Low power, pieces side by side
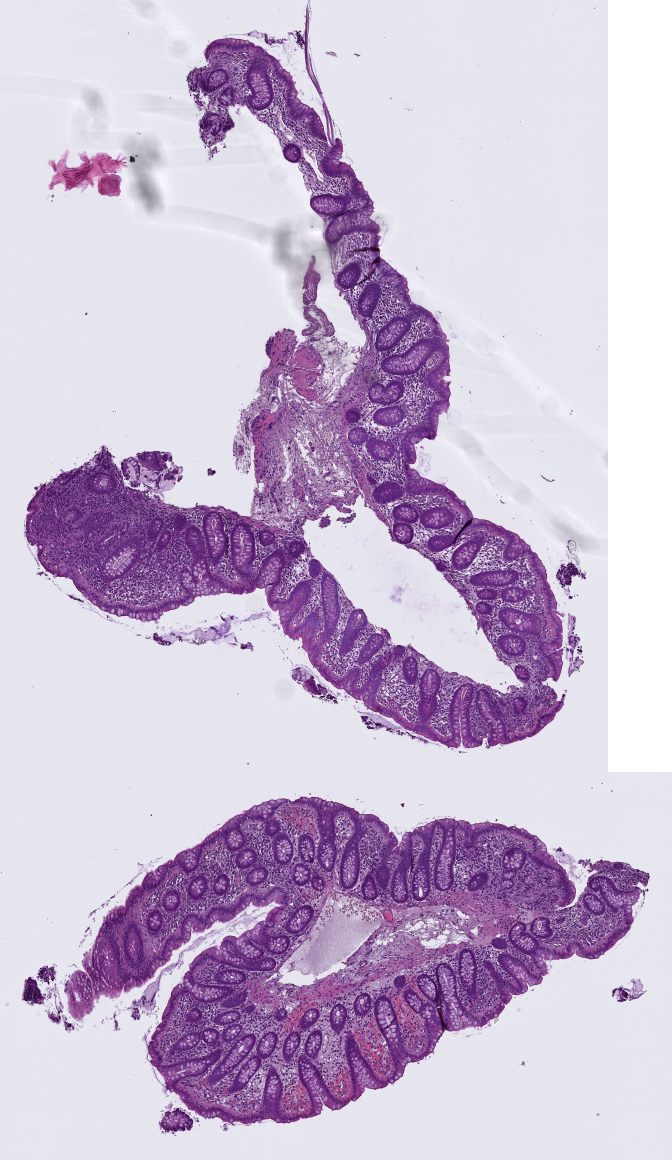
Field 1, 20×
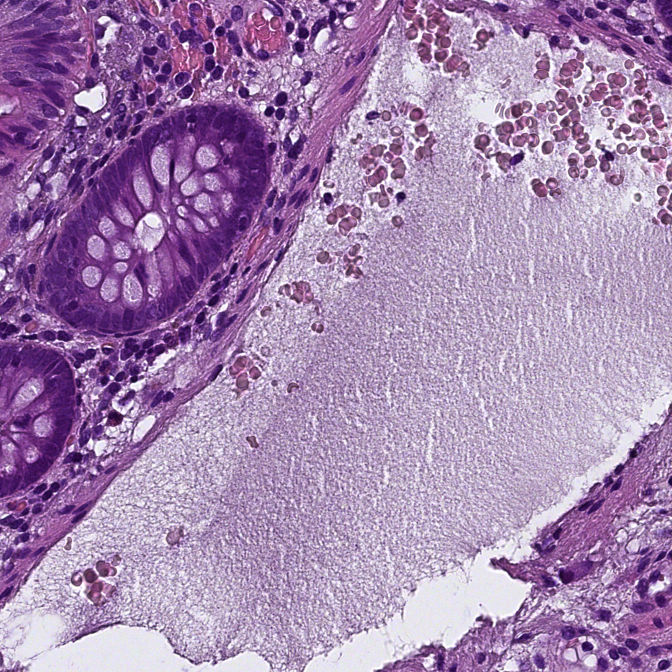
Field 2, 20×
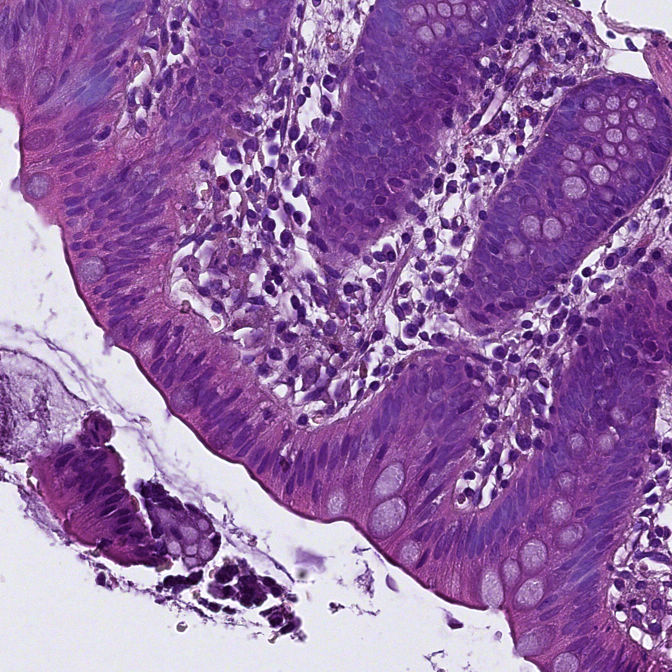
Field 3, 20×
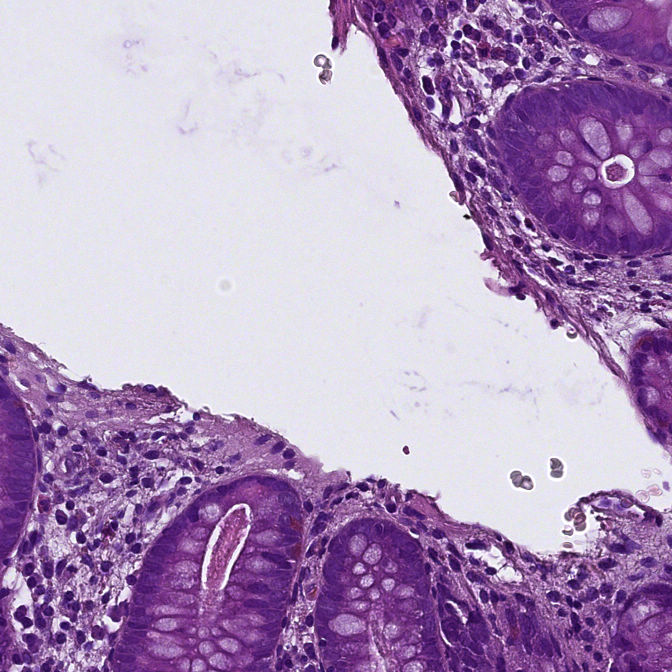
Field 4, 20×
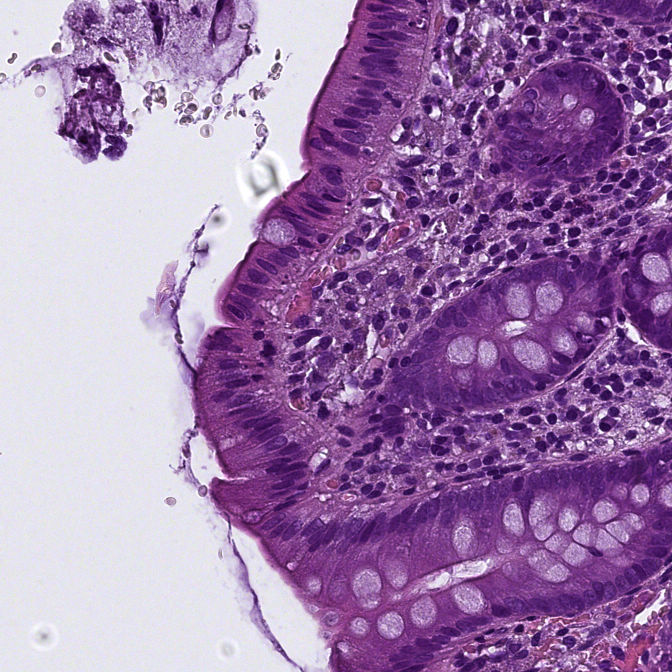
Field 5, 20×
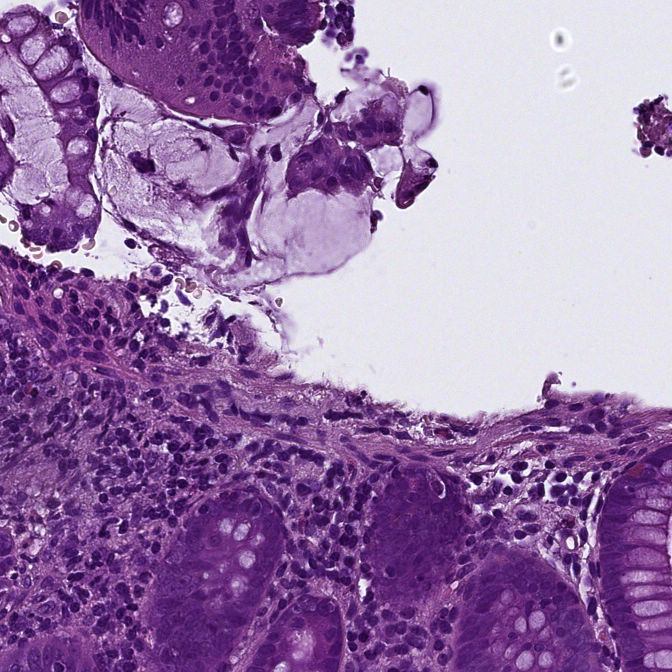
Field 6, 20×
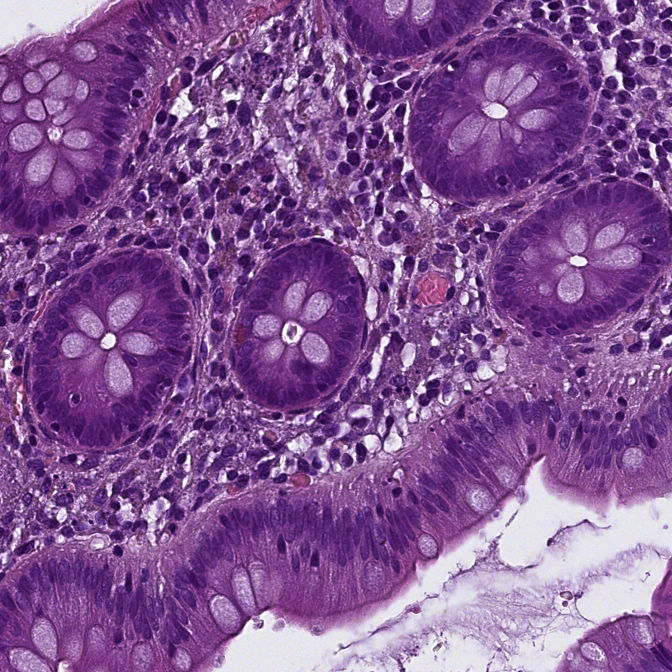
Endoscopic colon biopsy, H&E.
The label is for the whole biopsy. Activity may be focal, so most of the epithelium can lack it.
No active colitis: no neutrophils within the epithelium.